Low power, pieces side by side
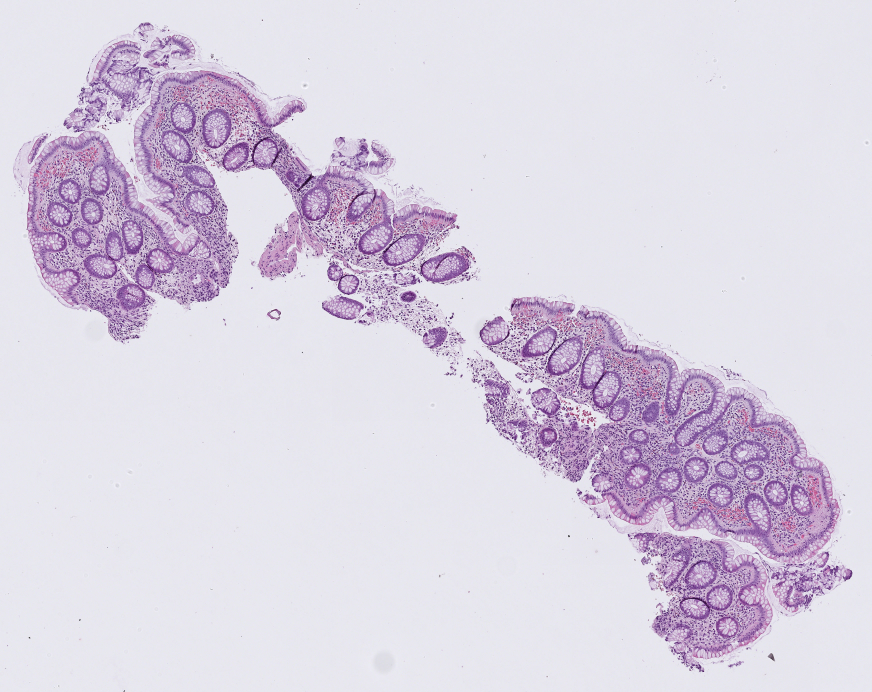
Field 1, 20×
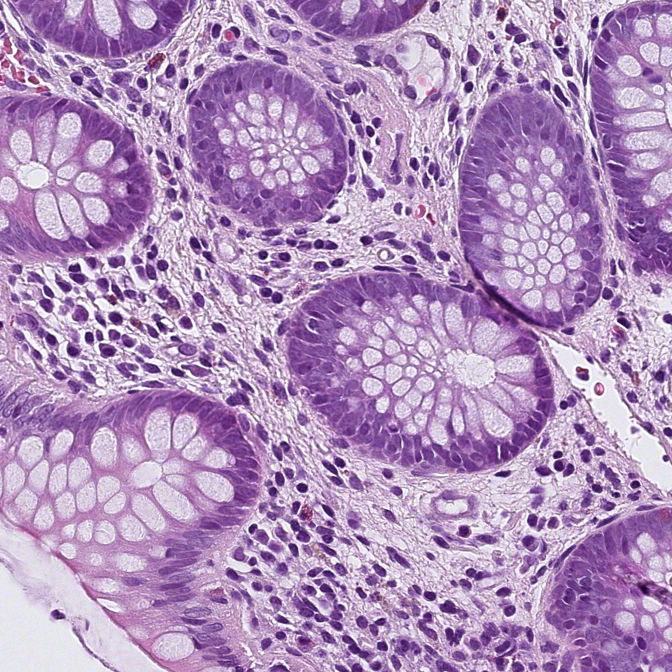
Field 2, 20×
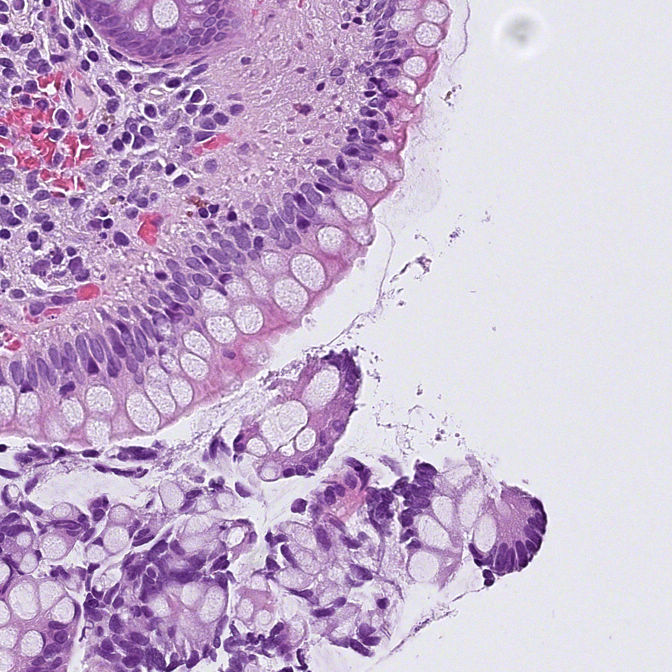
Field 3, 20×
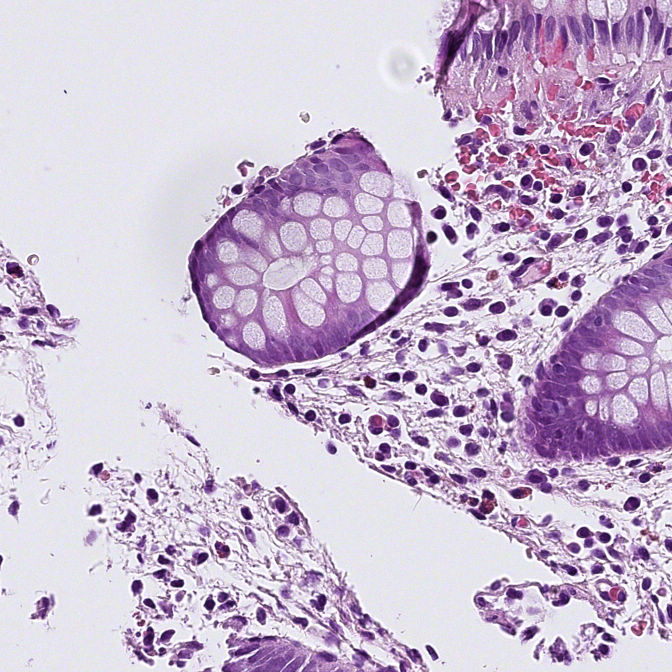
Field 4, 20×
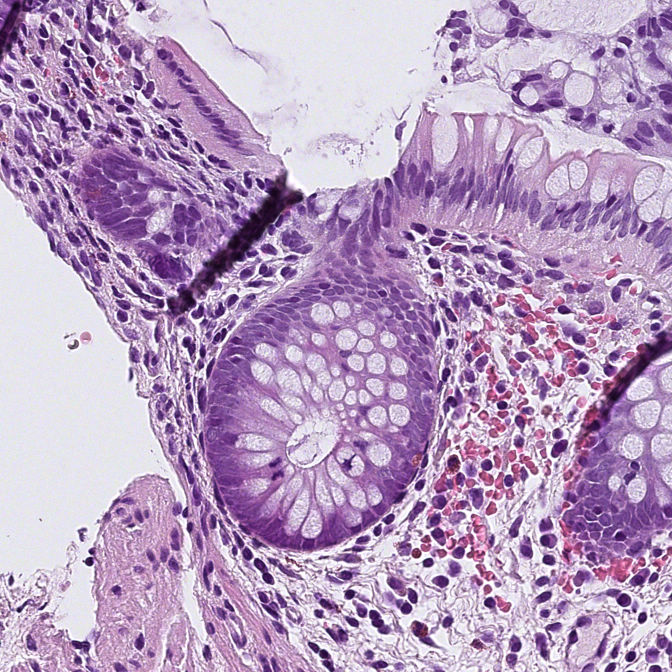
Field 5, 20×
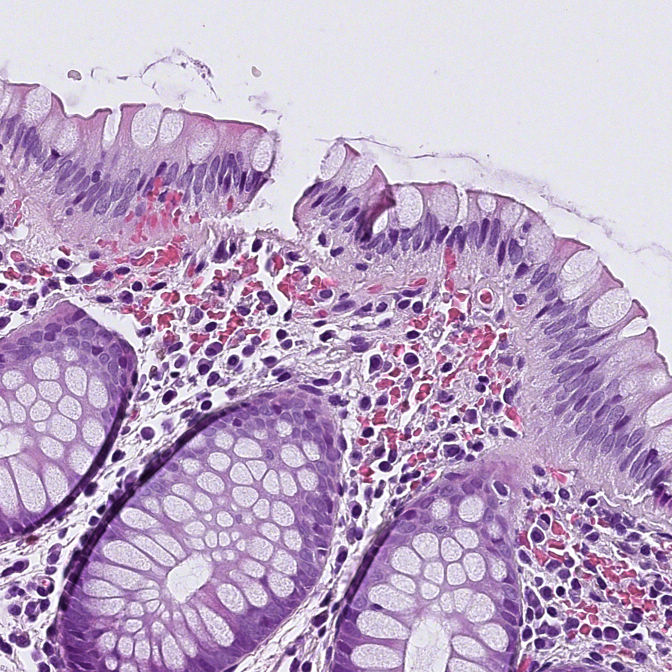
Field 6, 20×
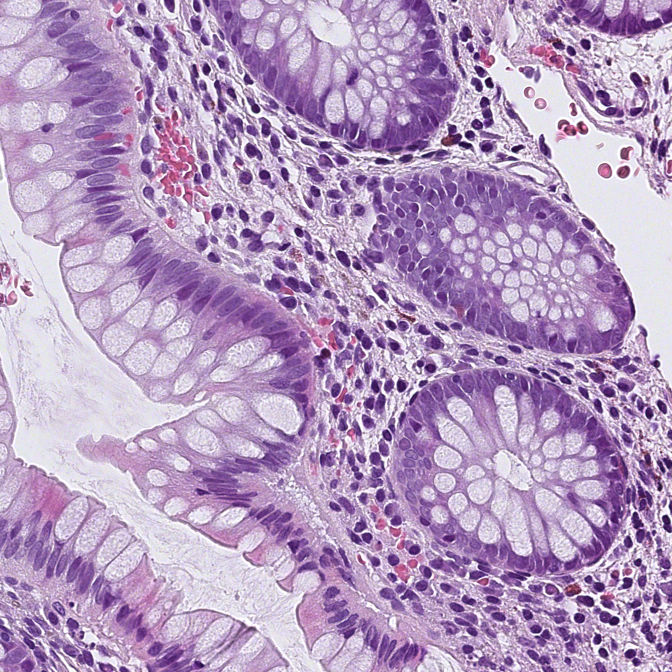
Endoscopic colon biopsy, H&E.
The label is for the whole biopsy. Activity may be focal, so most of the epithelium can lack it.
No active colitis: no neutrophils within the epithelium.